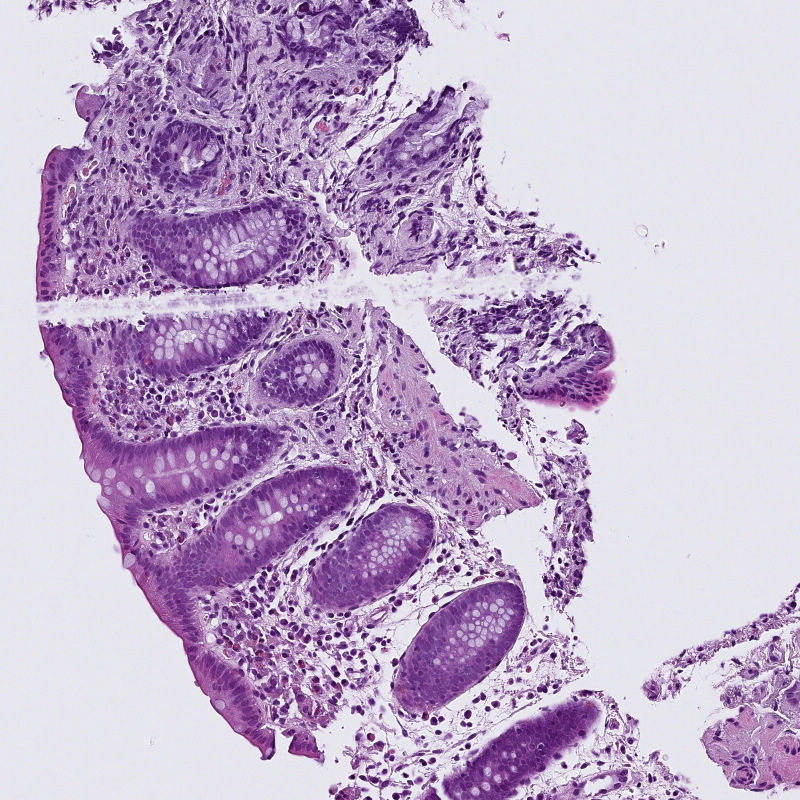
Colon biopsy, H&E, 10×.
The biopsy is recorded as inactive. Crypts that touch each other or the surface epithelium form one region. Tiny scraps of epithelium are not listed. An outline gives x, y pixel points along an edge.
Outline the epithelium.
84,85 77,91 74,106 77,114 90,126 101,113 107,99 102,94 91,93 88,86
177,120 155,137 149,168 167,188 187,192 198,189 216,175 224,155 225,139 214,128 202,123
280,27 283,45 308,63 329,56 358,24 399,47 431,46 429,34 409,5 414,0 301,0
488,102 472,95 459,116 452,105 455,89 447,85 436,102 429,97 381,145 381,169 410,175 437,162 460,143 467,128 478,126
79,146 55,148 41,173 35,283 37,298 42,302 53,302 63,288 67,264 61,229 62,202 72,177 86,156 86,151
307,218 284,198 190,218 138,212 126,232 161,271 211,291 240,288 274,270 302,242
45,321 39,327 44,351 71,409 85,471 100,486 99,505 113,528 124,567 159,619 181,640 195,681 215,711 263,757 271,758 276,753 276,734 243,673 207,642 199,596 243,582 342,511 359,486 354,474 334,465 285,473 235,503 205,533 172,553 156,553 143,540 143,519 151,510 182,505 255,475 279,452 284,438 278,427 234,425 157,442 128,443 110,430 94,406 98,365 138,367 165,380 184,377 239,357 268,330 272,319 268,313 245,310 185,318 159,315 115,328 94,349 66,325
334,347 323,338 310,338 277,353 266,362 256,379 257,399 285,408 310,407 322,401 340,377 341,365
605,329 596,321 578,325 576,333 592,347 592,357 578,362 551,380 524,386 522,396 547,406 585,411 602,405 612,391 613,375 609,366 616,355 614,344
434,519 421,507 400,503 383,506 363,522 344,548 324,560 308,587 311,600 329,610 342,610 401,585 431,551 436,533
518,586 496,581 472,588 421,630 400,665 394,689 404,709 427,712 444,706 501,663 527,613
282,733 283,736 290,739 290,753 309,758 322,765 325,762 325,752 318,748 315,737 308,732 295,727 288,728
600,710 588,701 569,701 538,717 515,723 475,759 447,777 441,784 441,796 433,789 423,799 511,797 526,777 544,771 566,749 585,738 597,723
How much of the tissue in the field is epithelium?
About 30%.